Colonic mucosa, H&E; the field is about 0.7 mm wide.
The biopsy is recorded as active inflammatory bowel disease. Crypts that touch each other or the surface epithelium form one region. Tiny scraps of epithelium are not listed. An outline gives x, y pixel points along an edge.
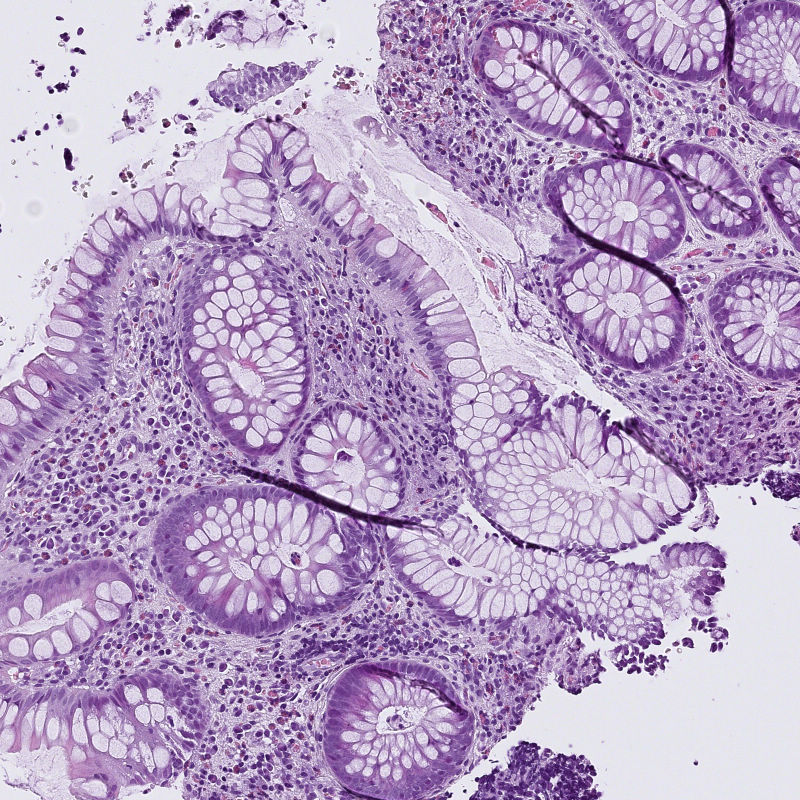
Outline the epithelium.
0,394 16,413 0,420 0,491 111,378 106,301 124,268 161,239 218,247 181,259 183,364 211,423 238,450 277,453 307,407 312,359 287,270 258,248 270,225 237,218 230,206 274,221 280,178 303,216 397,303 446,405 469,500 494,531 481,535 453,496 401,514 409,481 395,443 369,413 335,402 299,437 293,483 206,486 160,518 152,545 186,606 247,637 352,605 375,574 380,533 399,581 446,625 502,632 521,619 573,622 615,642 608,652 619,668 660,643 667,617 711,616 725,582 725,556 705,541 662,547 656,566 611,559 656,542 695,505 697,480 670,437 641,418 610,423 578,395 547,406 534,379 509,366 488,373 456,296 427,303 450,289 433,268 424,275 424,259 401,241 383,254 378,245 392,234 355,194 330,203 339,184 313,157 301,160 307,135 280,119 258,119 235,139 236,154 255,132 270,146 253,146 257,170 227,161 222,206 208,210 201,193 187,202 181,187 169,207 152,197 152,219 118,205 90,224 44,328 49,344; excluding 439,546 443,544 447,550 461,555 474,567 495,573 496,580 491,585 485,585 477,578 462,575 449,568 441,558; excluding 304,508 306,518 301,528 307,532 307,536 300,545 309,559 308,565 304,568 294,568 281,561 275,573 266,573 263,570 263,564 271,554 269,552 262,553 260,544 274,543 281,536 285,525 293,522 296,509 298,507; excluding 551,476 565,470 573,470 572,463 577,462 586,471 591,470 596,477 605,477 614,482 617,480 619,484 617,487 609,485 601,495 596,495 586,490 578,491 571,487 556,485 552,482; excluding 348,450 357,452 364,465 364,476 357,487 350,486 345,488 342,486 342,482 336,479 335,468 352,463 354,457 347,452; excluding 229,362 236,362 243,370 251,371 260,378 263,384 263,390 259,397 251,396 239,385 229,369
204,38 210,41 219,35 223,40 238,48 247,43 254,46 261,41 266,44 281,45 284,37 291,35 293,29 278,14 269,14 261,19 250,15 244,9 238,9 218,15 208,25
305,72 289,63 266,67 252,64 220,76 210,86 209,95 220,106 243,111 287,89
494,22 472,60 485,90 527,130 610,153 543,183 547,205 591,249 556,274 559,309 617,365 669,366 686,341 687,305 657,264 680,244 688,216 732,240 752,237 763,221 755,195 730,159 706,146 678,143 657,161 631,156 630,104 587,49 526,21; excluding 609,295 616,291 626,290 640,300 642,311 636,316 629,318 618,315 608,305
581,0 636,63 684,82 725,75 754,118 799,132 799,85 785,75 790,54 799,78 799,6 768,0 735,15 726,0 662,0 686,26 673,25 657,51 667,20 658,16 657,0
782,156 762,173 760,190 779,228 799,252 799,161
724,277 708,311 733,363 769,382 798,378 799,276 751,266
0,574 0,744 9,733 12,753 24,744 33,750 42,744 60,747 77,799 118,799 122,786 153,784 179,771 183,753 201,740 211,719 196,677 154,670 92,692 29,690 11,676 12,669 84,653 121,623 138,598 128,572 113,560 95,559 48,576; excluding 1,634 1,621 4,621 13,627 21,627 34,619 27,609 27,601 31,597 36,597 39,600 39,615 41,617 44,617 49,612 64,603 68,603 70,601 78,599 81,602 80,609 73,613 69,620 65,623 55,625 45,631 40,631 34,634 27,634 23,632 9,632 4,635
436,669 414,661 371,662 348,670 333,687 324,754 333,774 358,799 422,799 461,772 475,719
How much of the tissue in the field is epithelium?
About 50%.